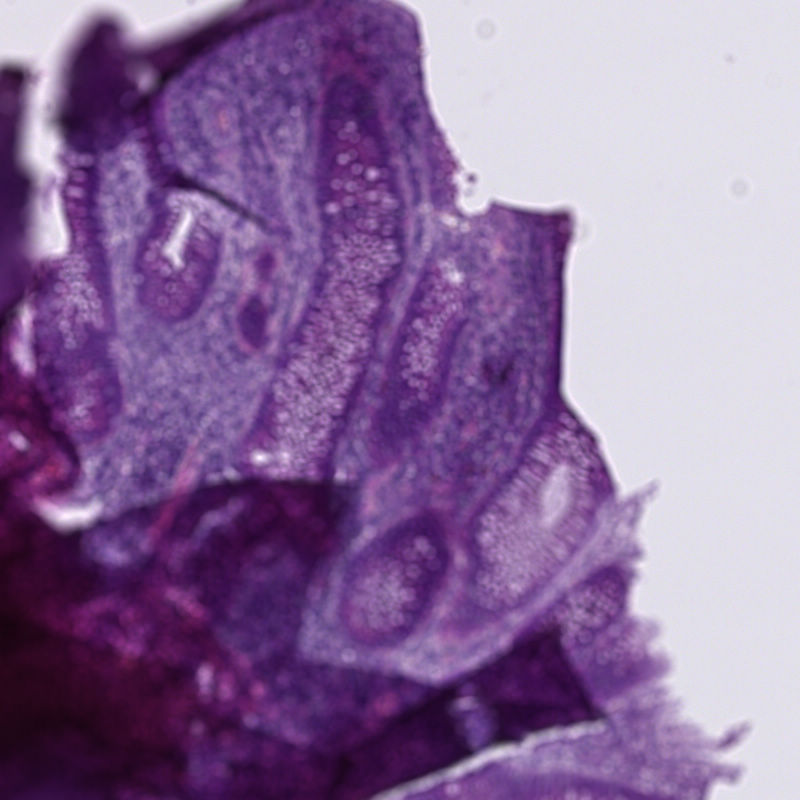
Colonic mucosa, H&E; the field is about 0.7 mm wide.
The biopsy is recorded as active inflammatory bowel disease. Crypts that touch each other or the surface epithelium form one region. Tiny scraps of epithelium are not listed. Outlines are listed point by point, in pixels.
Epithelium:
(156, 103) (129, 124) (146, 194) (144, 240) (134, 275) (145, 315) (162, 328) (176, 329) (191, 320) (212, 286) (220, 227) (213, 210) (177, 173) (166, 109)
(355, 78) (335, 81) (322, 99) (319, 286) (236, 452) (239, 470) (256, 483) (315, 482) (330, 472) (401, 272) (400, 170) (381, 103)
(67, 154) (62, 194) (71, 247) (64, 255) (40, 259) (35, 268) (32, 352) (42, 398) (58, 429) (86, 441) (106, 433) (117, 419) (119, 373) (108, 343) (114, 302) (96, 174) (87, 160)
(442, 255) (425, 259) (406, 287) (375, 399) (370, 449) (385, 466) (411, 458) (431, 433) (477, 300) (472, 283)
(569, 401) (543, 408) (466, 523) (470, 567) (441, 620) (454, 643) (491, 634) (560, 584) (620, 492) (599, 437)
(435, 519) (405, 519) (366, 549) (347, 572) (343, 617) (359, 640) (404, 637) (432, 609) (450, 566) (446, 533)
(635, 561) (615, 563) (563, 591) (538, 621) (526, 627) (529, 633) (554, 629) (561, 634) (562, 653) (599, 705) (673, 669) (667, 653) (654, 647) (661, 633) (658, 624) (632, 612) (632, 592) (640, 577)
(403, 799) (681, 799) (656, 787) (621, 789) (531, 765) (496, 761) (453, 781) (440, 779)
Epithelium makes up about 25% of the tissue, in 8 regions, 1 cut by the border.